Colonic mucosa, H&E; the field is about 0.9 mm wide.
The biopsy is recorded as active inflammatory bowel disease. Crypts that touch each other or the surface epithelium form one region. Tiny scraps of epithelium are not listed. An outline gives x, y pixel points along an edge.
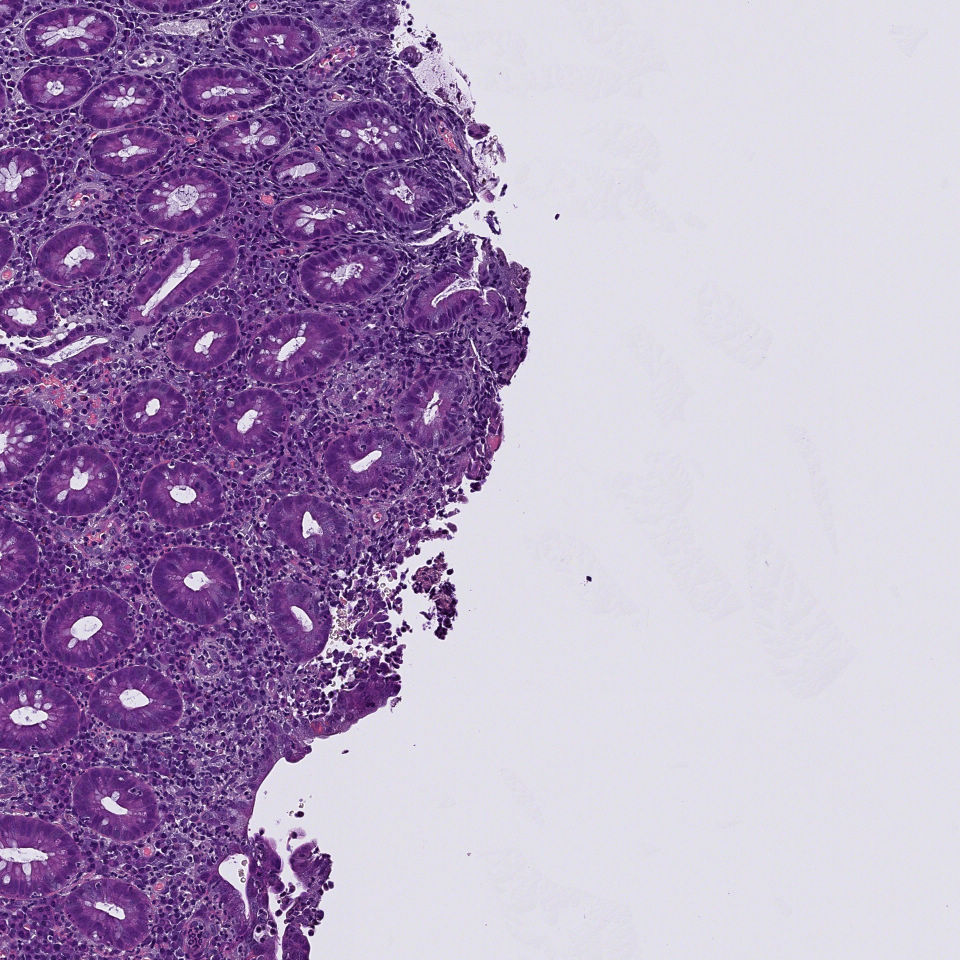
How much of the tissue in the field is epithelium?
About 40%.
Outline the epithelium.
(22, 0) (0, 0) (0, 29) (9, 26) (17, 18) (22, 8)
(24, 76) (21, 91) (27, 102) (38, 109) (66, 109) (77, 103) (91, 85) (91, 77) (85, 70) (70, 63) (40, 64)
(26, 31) (28, 46) (39, 56) (87, 58) (108, 48) (115, 37) (115, 24) (91, 8) (67, 7) (36, 18)
(141, 75) (125, 75) (108, 81) (93, 92) (82, 107) (84, 117) (92, 126) (110, 131) (96, 140) (91, 158) (100, 171) (112, 177) (148, 169) (170, 146) (170, 140) (156, 129) (122, 128) (153, 116) (163, 100) (160, 87)
(129, 0) (144, 11) (164, 15) (184, 14) (205, 8) (219, 0)
(182, 84) (187, 105) (210, 118) (255, 110) (270, 96) (268, 85) (259, 76) (239, 68) (200, 67)
(289, 128) (273, 115) (251, 116) (223, 127) (212, 137) (211, 144) (229, 161) (250, 166) (265, 162) (282, 150) (289, 140)
(230, 35) (240, 51) (277, 67) (300, 63) (319, 47) (316, 30) (298, 17) (252, 15) (240, 21)
(325, 130) (327, 139) (339, 152) (373, 165) (409, 159) (425, 147) (426, 134) (418, 131) (407, 118) (376, 101) (354, 102) (341, 107)
(352, 9) (353, 19) (360, 26) (370, 30) (388, 31) (393, 29) (397, 22) (394, 0) (359, 0)
(0, 225) (0, 271) (5, 266) (14, 250) (14, 243) (11, 235) (4, 227)
(35, 153) (23, 149) (0, 153) (1, 213) (18, 211) (41, 195) (47, 184) (47, 172)
(100, 230) (81, 224) (55, 236) (38, 255) (41, 275) (65, 286) (97, 277) (108, 261) (108, 245)
(231, 243) (204, 235) (177, 245) (152, 267) (122, 304) (119, 323) (141, 329) (150, 327) (214, 286) (235, 260)
(229, 189) (219, 176) (207, 169) (195, 166) (173, 168) (161, 174) (142, 193) (137, 208) (151, 225) (183, 233) (204, 226) (222, 214) (229, 200)
(272, 165) (270, 173) (278, 183) (310, 190) (306, 195) (285, 202) (274, 213) (274, 222) (286, 237) (309, 243) (362, 233) (375, 225) (375, 217) (359, 201) (346, 194) (320, 190) (329, 181) (329, 171) (315, 151) (294, 151)
(396, 255) (372, 241) (338, 246) (307, 261) (301, 270) (301, 279) (305, 289) (320, 303) (339, 305) (360, 301) (376, 294) (397, 272)
(369, 176) (366, 189) (383, 213) (400, 225) (419, 231) (438, 218) (452, 197) (450, 189) (419, 168) (386, 168)
(470, 243) (456, 260) (427, 276) (409, 296) (405, 306) (406, 316) (416, 328) (436, 333) (448, 329) (460, 320) (488, 322) (505, 312) (507, 305) (495, 291) (484, 294) (465, 289) (445, 294) (450, 286) (466, 279) (472, 269) (475, 251)
(115, 329) (100, 322) (86, 323) (48, 346) (12, 351) (0, 345) (0, 366) (10, 366) (0, 371) (0, 389) (80, 375) (87, 367) (116, 353) (120, 341) (113, 336)
(0, 295) (0, 328) (12, 337) (34, 340) (47, 337) (55, 325) (55, 310) (43, 290) (12, 286)
(163, 381) (144, 381) (138, 384) (123, 403) (126, 424) (136, 433) (160, 432) (173, 426) (182, 417) (185, 399)
(234, 320) (222, 313) (193, 320) (170, 345) (173, 359) (197, 372) (222, 364) (233, 353) (238, 340)
(344, 332) (333, 319) (323, 314) (303, 312) (285, 315) (275, 320) (253, 344) (248, 369) (254, 377) (273, 384) (284, 384) (316, 374) (341, 356) (345, 347)
(448, 371) (434, 372) (419, 380) (395, 408) (403, 432) (430, 450) (456, 445) (466, 433) (465, 386)
(30, 409) (20, 406) (0, 408) (0, 435) (6, 436) (0, 453) (0, 486) (25, 476) (45, 452) (48, 444) (46, 426)
(98, 450) (80, 446) (56, 457) (40, 478) (41, 501) (69, 516) (101, 510) (117, 490) (117, 474) (111, 460)
(147, 477) (142, 488) (146, 506) (151, 515) (169, 527) (195, 528) (217, 519) (223, 512) (219, 481) (202, 465) (186, 462) (161, 465)
(272, 391) (251, 389) (224, 401) (212, 417) (213, 433) (219, 443) (237, 453) (259, 454) (271, 449) (288, 422) (286, 406)
(271, 508) (268, 525) (288, 546) (325, 565) (341, 558) (348, 544) (347, 521) (336, 508) (308, 494) (287, 497)
(411, 450) (390, 432) (364, 430) (336, 440) (326, 453) (325, 468) (336, 486) (353, 495) (386, 483) (405, 488) (415, 476)
(1, 609) (0, 609) (0, 660) (10, 650) (13, 642) (13, 627) (9, 619)
(0, 517) (0, 597) (17, 589) (37, 564) (37, 545) (32, 536)
(102, 589) (73, 595) (51, 614) (44, 640) (56, 659) (91, 668) (114, 658) (131, 642) (134, 628) (127, 606); excluding (96, 618) (101, 623) (101, 626) (92, 635) (86, 639) (80, 639) (75, 635) (74, 625) (78, 621) (87, 617)
(169, 552) (157, 563) (153, 574) (156, 595) (165, 607) (181, 619) (200, 625) (211, 624) (225, 616) (238, 596) (236, 574) (229, 561) (219, 553) (199, 547) (181, 547)
(281, 582) (270, 593) (269, 620) (290, 657) (302, 663) (313, 659) (326, 647) (332, 630) (332, 615) (328, 606) (304, 585)
(379, 595) (374, 598) (368, 614) (357, 627) (357, 633) (360, 637) (369, 639) (376, 644) (384, 641) (390, 632) (389, 617) (385, 610) (385, 604)
(0, 690) (0, 749) (42, 753) (64, 745) (77, 733) (79, 709) (59, 687) (25, 678); excluding (11, 715) (14, 711) (30, 708) (34, 713) (38, 711) (44, 712) (47, 717) (39, 722) (22, 724) (15, 722)
(91, 695) (94, 714) (118, 731) (145, 734) (166, 730) (182, 713) (182, 700) (174, 684) (147, 667) (112, 673)
(398, 683) (394, 679) (379, 677) (364, 681) (354, 689) (342, 692) (332, 712) (324, 719) (289, 717) (267, 723) (264, 729) (266, 744) (253, 767) (251, 789) (255, 791) (281, 759) (294, 764) (310, 754) (312, 748) (308, 741) (344, 733) (399, 692)
(0, 813) (0, 851) (15, 851) (22, 857) (16, 860) (0, 854) (0, 894) (26, 899) (65, 885) (79, 862) (69, 835) (36, 818)
(67, 899) (70, 918) (94, 942) (123, 950) (137, 945) (148, 930) (149, 903) (125, 882) (91, 880)
(81, 778) (74, 804) (79, 817) (95, 831) (131, 842) (153, 830) (158, 821) (157, 802) (147, 786) (112, 768) (97, 768)
(219, 844) (201, 866) (201, 877) (253, 959) (277, 959) (278, 926) (269, 909) (269, 890) (279, 893) (284, 888) (280, 857) (260, 833); excluding (242, 855) (245, 857) (242, 863) (248, 867) (248, 870) (246, 872) (241, 869) (238, 871) (240, 880) (245, 885) (244, 894) (242, 894) (219, 871) (222, 863) (233, 859) (235, 856)
(313, 843) (300, 847) (290, 859) (294, 873) (307, 887) (307, 891) (294, 900) (294, 904) (286, 913) (284, 921) (288, 925) (283, 936) (282, 959) (309, 959) (309, 943) (300, 926) (307, 926) (311, 930) (319, 923) (323, 912) (316, 908) (323, 891) (333, 884) (329, 879) (332, 871) (331, 857) (327, 853) (322, 853)